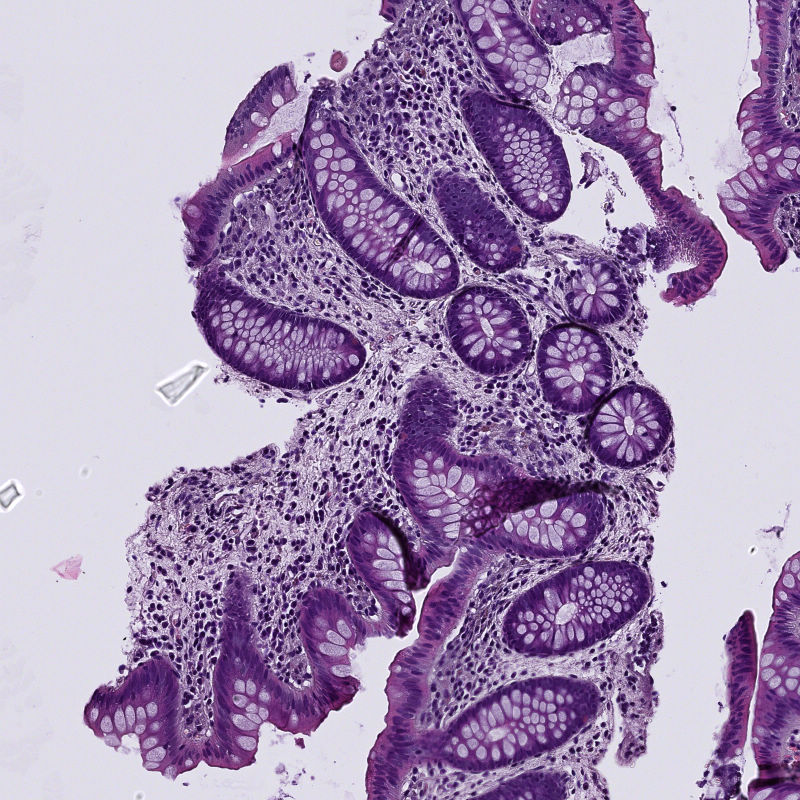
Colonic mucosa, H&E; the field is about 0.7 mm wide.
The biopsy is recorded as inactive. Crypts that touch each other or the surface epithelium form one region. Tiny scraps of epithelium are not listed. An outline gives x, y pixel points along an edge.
Epithelium:
(268, 72) (226, 129) (222, 157) (227, 163) (182, 208) (189, 265) (194, 268) (207, 260) (238, 196) (289, 163) (303, 161) (321, 219) (359, 266) (407, 298) (429, 301) (451, 293) (461, 275) (456, 256) (427, 221) (375, 175) (327, 107) (323, 92) (312, 94) (301, 130) (281, 134) (247, 158) (232, 161) (250, 150) (273, 117) (298, 95) (289, 67)
(379, 13) (386, 21) (390, 23) (395, 22) (413, 0) (382, 0)
(451, 0) (471, 47) (508, 99) (480, 90) (461, 101) (465, 125) (509, 197) (543, 223) (565, 213) (573, 183) (562, 140) (535, 109) (546, 95) (540, 81) (552, 69) (538, 37) (555, 46) (582, 36) (609, 37) (610, 60) (578, 66) (559, 88) (557, 102) (571, 129) (625, 159) (650, 200) (656, 226) (626, 226) (617, 254) (578, 259) (564, 282) (568, 320) (541, 338) (537, 372) (555, 408) (586, 415) (584, 436) (602, 462) (623, 470) (643, 466) (668, 441) (671, 413) (650, 388) (613, 388) (613, 356) (598, 329) (626, 316) (631, 298) (621, 273) (629, 268) (641, 275) (639, 264) (647, 261) (657, 273) (675, 262) (690, 263) (671, 273) (661, 292) (666, 301) (685, 306) (711, 290) (728, 259) (714, 222) (680, 190) (663, 187) (662, 140) (648, 124) (656, 53) (647, 16) (634, 0) (534, 0) (534, 33) (512, 0)
(792, 0) (756, 1) (760, 56) (753, 69) (759, 85) (742, 101) (737, 114) (749, 163) (728, 181) (731, 195) (718, 198) (729, 224) (752, 244) (771, 272) (790, 256) (776, 228) (778, 206) (785, 196) (799, 192) (799, 134) (781, 116) (787, 13)
(438, 176) (433, 181) (437, 209) (447, 229) (470, 259) (496, 274) (513, 269) (520, 262) (523, 249) (517, 231) (504, 213) (472, 180) (450, 172)
(604, 507) (581, 484) (529, 478) (501, 455) (461, 454) (450, 442) (458, 412) (450, 389) (435, 376) (421, 377) (405, 395) (391, 467) (422, 531) (420, 543) (378, 512) (359, 514) (347, 538) (356, 569) (381, 604) (380, 621) (366, 621) (332, 589) (310, 592) (301, 606) (300, 635) (312, 682) (292, 690) (261, 659) (252, 581) (235, 571) (222, 599) (208, 736) (193, 740) (180, 732) (179, 681) (162, 659) (140, 666) (121, 685) (98, 689) (84, 721) (103, 738) (135, 737) (144, 766) (166, 776) (201, 762) (235, 771) (255, 759) (264, 724) (304, 734) (352, 700) (359, 685) (353, 650) (415, 627) (417, 637) (389, 667) (388, 712) (367, 761) (367, 799) (402, 799) (418, 765) (478, 774) (552, 752) (597, 716) (601, 696) (592, 683) (561, 676) (516, 681) (443, 730) (421, 728) (434, 663) (481, 575) (503, 554) (550, 559) (585, 551) (603, 530)
(197, 282) (195, 318) (206, 342) (249, 378) (308, 394) (351, 379) (366, 361) (343, 326) (255, 297) (216, 269)
(468, 286) (449, 305) (442, 330) (472, 370) (487, 376) (509, 373) (527, 357) (533, 338) (524, 312) (502, 290)
(650, 583) (627, 561) (576, 563) (515, 600) (503, 623) (505, 641) (534, 658) (585, 650) (636, 617) (650, 597)
(799, 551) (773, 589) (762, 643) (748, 613) (725, 641) (729, 713) (707, 763) (721, 789) (713, 799) (799, 799) (799, 781) (784, 762) (786, 738) (799, 722); excluding (749, 742) (750, 749) (757, 767) (757, 776) (748, 784) (747, 793) (744, 794) (742, 792) (741, 785) (745, 764) (745, 746) (746, 743)
(568, 781) (559, 771) (529, 771) (469, 799) (565, 799)
Epithelium makes up about 55% of the tissue, in 11 regions, 6 cut by the border.